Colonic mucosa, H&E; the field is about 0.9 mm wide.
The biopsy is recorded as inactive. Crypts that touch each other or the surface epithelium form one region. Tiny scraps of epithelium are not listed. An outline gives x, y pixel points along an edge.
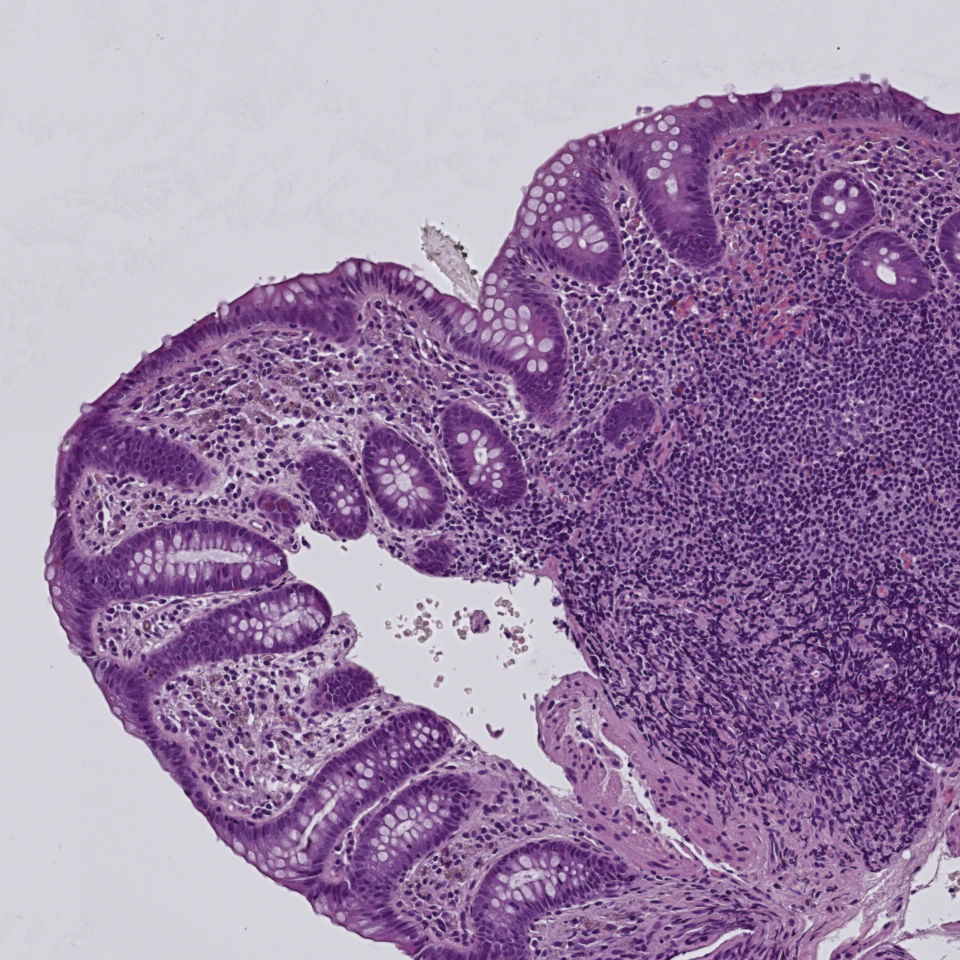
Epithelium makes up about 30% of the tissue, in 11 regions, 2 cut by the border.
Epithelium:
959,113 940,112 879,82 704,95 619,128 573,139 541,166 512,231 482,277 475,305 441,291 401,264 350,258 329,272 302,273 255,287 165,339 66,434 56,466 55,524 44,557 44,578 59,625 112,714 151,751 219,840 261,874 303,896 336,925 365,939 392,944 411,959 533,959 534,922 559,909 617,895 633,883 636,873 617,857 570,841 530,842 497,859 481,882 470,909 473,946 460,948 435,940 397,907 400,880 473,818 492,793 484,778 447,773 408,787 376,814 358,839 349,872 336,880 329,872 333,849 357,817 453,748 447,721 424,707 394,716 334,755 289,808 273,819 252,822 207,793 187,747 157,724 155,696 180,672 245,656 291,655 318,643 330,627 331,606 315,587 294,583 196,618 167,643 133,661 109,656 94,633 95,618 108,604 246,591 279,579 289,565 282,549 237,523 211,518 163,523 128,537 108,554 86,554 73,526 74,499 86,475 134,475 188,494 211,489 219,477 214,467 188,446 129,424 125,407 159,376 259,328 307,328 344,343 354,334 360,311 372,296 398,303 432,338 463,358 504,374 522,397 525,410 540,423 555,425 562,417 568,345 547,277 565,273 603,286 618,280 624,256 607,206 614,187 624,184 633,192 657,239 673,257 696,269 707,268 724,251 711,199 713,151 724,140 747,131 875,126 959,146
834,171 819,181 810,200 809,217 822,234 842,239 864,227 876,209 873,196 858,178 844,171
850,255 847,261 849,279 874,299 911,302 922,297 928,290 931,281 920,258 895,233 872,233
944,224 938,245 945,263 959,282 959,212
258,494 258,507 275,524 286,530 291,530 299,524 300,509 288,498 274,490 263,490
309,450 298,463 299,477 319,515 340,537 361,537 370,522 370,509 356,475 335,454
378,427 366,439 362,452 364,478 373,500 398,526 413,531 432,528 448,502 442,482 408,440 387,427
457,402 441,419 442,446 452,471 465,491 482,506 498,511 508,509 527,489 518,452 492,419
655,404 645,396 636,396 619,403 609,413 603,425 604,436 612,443 624,445 648,431 658,415
443,539 432,539 421,546 416,553 415,567 417,570 437,576 447,569 451,562 453,550 448,542
375,679 367,670 353,663 333,668 312,682 308,691 310,705 322,714 355,707 368,699 375,686